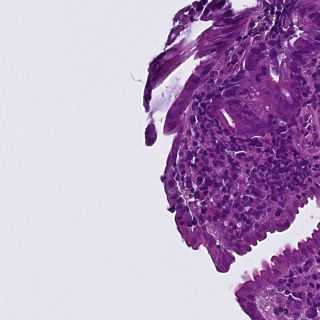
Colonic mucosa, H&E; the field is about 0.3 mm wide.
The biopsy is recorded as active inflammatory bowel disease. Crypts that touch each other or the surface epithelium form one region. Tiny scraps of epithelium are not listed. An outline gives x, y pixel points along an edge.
Epithelium:
(213, 0) (205, 7) (200, 16) (201, 21) (210, 22) (211, 24) (192, 44) (187, 44) (182, 40) (166, 49) (150, 63) (144, 91) (144, 105) (147, 111) (153, 91) (189, 57) (194, 56) (198, 64) (179, 97) (169, 109) (163, 125) (163, 134) (172, 137) (172, 145) (166, 160) (164, 174) (160, 179) (163, 183) (170, 209) (174, 214) (175, 223) (183, 238) (191, 239) (193, 247) (203, 246) (211, 256) (216, 268) (221, 272) (226, 272) (237, 255) (239, 256) (248, 252) (253, 246) (264, 240) (269, 233) (279, 233) (287, 230) (295, 220) (299, 209) (303, 208) (310, 200) (314, 200) (316, 204) (319, 204) (319, 182) (296, 194) (279, 217) (262, 222) (240, 239) (228, 245) (220, 242) (206, 227) (201, 226) (198, 220) (189, 212) (176, 181) (178, 149) (182, 143) (184, 129) (183, 116) (190, 103) (192, 94) (200, 81) (218, 70) (229, 49) (245, 30) (249, 18) (246, 10) (235, 9) (230, 0)
(318, 6) (293, 2) (284, 8) (268, 37) (207, 110) (214, 123) (230, 134) (252, 136) (285, 124) (301, 109) (308, 91) (306, 72) (319, 55)
(319, 223) (309, 238) (294, 247) (287, 246) (280, 253) (265, 260) (261, 268) (256, 269) (252, 277) (238, 289) (236, 300) (250, 319) (268, 319) (257, 305) (258, 295) (281, 279) (291, 268) (300, 265) (314, 254) (319, 247)
Epithelium makes up about 45% of the tissue, in 3 regions, 3 cut by the border.